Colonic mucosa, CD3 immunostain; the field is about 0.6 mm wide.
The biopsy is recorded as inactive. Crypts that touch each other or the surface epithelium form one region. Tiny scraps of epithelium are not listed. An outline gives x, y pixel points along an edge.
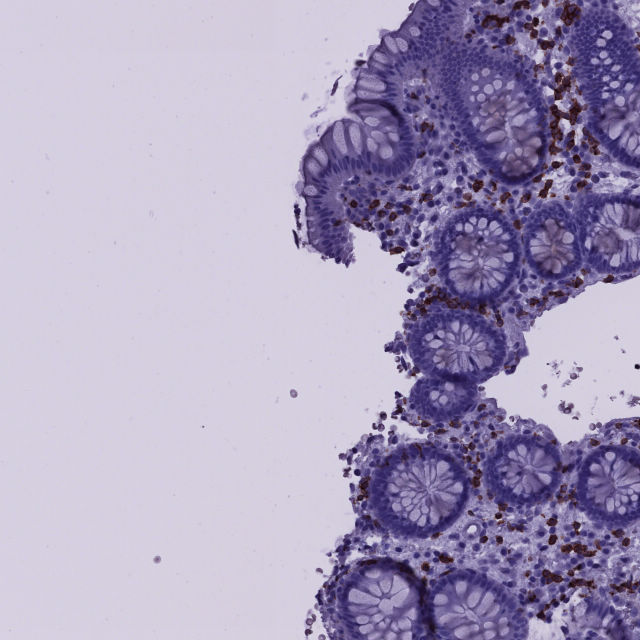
Epithelium makes up about 55% of the tissue, in 9 regions, 6 cut by the border.
Epithelium:
(483, 0) (418, 0) (353, 69) (347, 115) (328, 125) (299, 165) (306, 238) (317, 254) (337, 264) (353, 258) (354, 238) (339, 198) (346, 182) (397, 180) (415, 167) (419, 144) (404, 111) (413, 82) (432, 87) (496, 181) (517, 188) (545, 172) (550, 107) (532, 70) (467, 32) (469, 10)
(592, 7) (577, 15) (569, 37) (577, 92) (602, 146) (620, 164) (639, 170) (639, 57) (633, 33) (610, 8)
(639, 195) (585, 190) (571, 209) (552, 200) (531, 214) (521, 238) (498, 210) (475, 205) (436, 230) (433, 261) (452, 295) (470, 306) (498, 301) (515, 281) (522, 257) (547, 280) (566, 278) (585, 264) (605, 274) (636, 272)
(457, 309) (430, 314) (409, 336) (412, 360) (424, 372) (410, 394) (410, 405) (418, 415) (434, 421) (466, 416) (476, 405) (480, 386) (499, 370) (506, 355) (505, 337) (499, 330)
(432, 442) (401, 446) (379, 464) (371, 483) (370, 503) (377, 518) (405, 539) (443, 533) (469, 503) (470, 480) (464, 468)
(513, 434) (496, 445) (484, 464) (487, 493) (497, 504) (542, 504) (552, 497) (562, 480) (558, 444) (539, 435)
(602, 445) (579, 469) (576, 500) (599, 527) (626, 528) (639, 522) (639, 452) (622, 444)
(339, 594) (347, 639) (426, 639) (429, 631) (438, 639) (528, 639) (530, 633) (515, 598) (471, 569) (426, 587) (401, 561) (367, 559)
(569, 609) (570, 622) (578, 632) (594, 630) (603, 632) (609, 639) (639, 639) (639, 627) (630, 629) (617, 609) (591, 593)